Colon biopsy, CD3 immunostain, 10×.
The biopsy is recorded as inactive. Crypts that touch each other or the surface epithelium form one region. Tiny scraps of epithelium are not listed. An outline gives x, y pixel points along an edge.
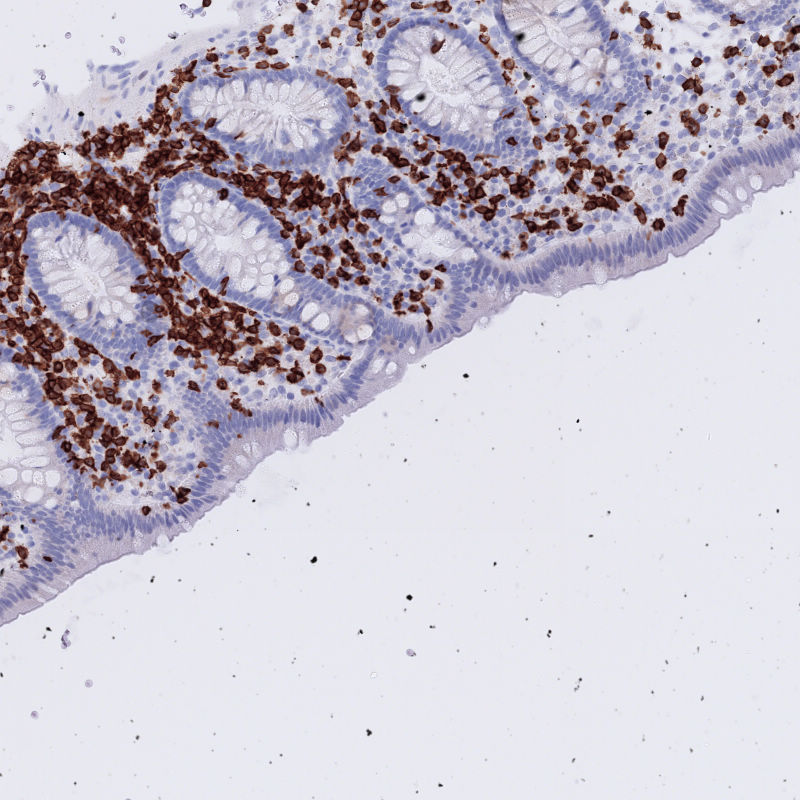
Epithelium:
(799, 119) (785, 131) (721, 155) (665, 222) (561, 242) (522, 264) (487, 256) (384, 159) (350, 157) (342, 179) (362, 219) (408, 258) (447, 280) (440, 313) (424, 320) (389, 313) (318, 278) (283, 226) (220, 180) (197, 170) (175, 174) (160, 192) (160, 223) (170, 252) (195, 281) (219, 297) (296, 325) (360, 357) (326, 394) (266, 407) (246, 406) (207, 382) (181, 383) (180, 406) (193, 423) (200, 451) (194, 473) (162, 506) (100, 504) (87, 468) (26, 357) (0, 343) (0, 440) (7, 427) (21, 449) (37, 450) (13, 462) (0, 460) (0, 499) (36, 536) (31, 558) (0, 581) (0, 627) (42, 607) (112, 559) (143, 555) (161, 536) (172, 541) (188, 532) (267, 457) (284, 451) (288, 432) (309, 445) (329, 436) (344, 416) (399, 383) (409, 364) (506, 311) (524, 292) (563, 296) (595, 285) (600, 274) (608, 282) (625, 280) (666, 264) (670, 255) (686, 256) (713, 236) (722, 220) (741, 214) (756, 194) (795, 177); excluding (422, 241) (437, 232) (441, 232) (444, 235) (444, 240) (441, 244) (444, 247) (451, 249) (453, 253) (449, 257) (438, 257) (430, 250) (421, 252)
(181, 95) (180, 111) (193, 126) (273, 169) (324, 162) (345, 141) (355, 108) (334, 79) (293, 68) (216, 72) (195, 79)
(389, 34) (375, 79) (412, 124) (477, 158) (508, 158) (530, 142) (528, 115) (491, 45) (437, 17) (412, 18); excluding (424, 56) (432, 58) (442, 64) (448, 72) (454, 76) (460, 89) (463, 92) (468, 92) (472, 98) (469, 107) (439, 103) (436, 101) (435, 97) (429, 95) (430, 90) (424, 86) (421, 79) (423, 76) (421, 67)
(492, 0) (520, 64) (567, 104) (622, 116) (651, 101) (652, 73) (596, 0)
(689, 0) (702, 11) (752, 30) (778, 27) (799, 4) (799, 0)
(32, 218) (21, 235) (22, 265) (54, 318) (80, 343) (125, 364) (158, 360) (169, 324) (134, 250) (118, 233) (79, 213) (51, 210)
Epithelium makes up about 45% of the tissue, in 6 regions, 3 cut by the border.